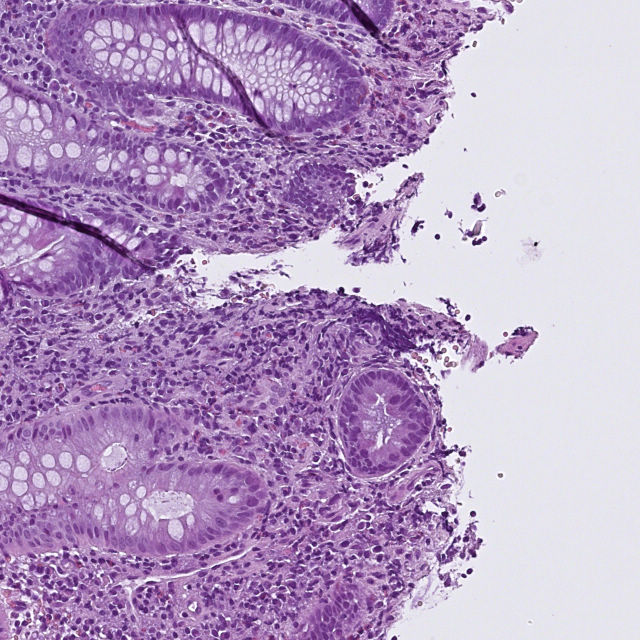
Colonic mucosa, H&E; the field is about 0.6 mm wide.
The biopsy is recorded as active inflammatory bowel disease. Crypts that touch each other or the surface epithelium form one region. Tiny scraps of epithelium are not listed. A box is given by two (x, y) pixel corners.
Epithelium:
(0, 73)-(227, 214)
(47, 3)-(369, 135)
(272, 0)-(395, 33)
(0, 193)-(175, 316)
(285, 159)-(347, 218)
(338, 369)-(433, 478)
(0, 404)-(270, 559)
(288, 582)-(375, 639)
Epithelium makes up about 35% of the tissue, in 8 regions, 5 cut by the border.